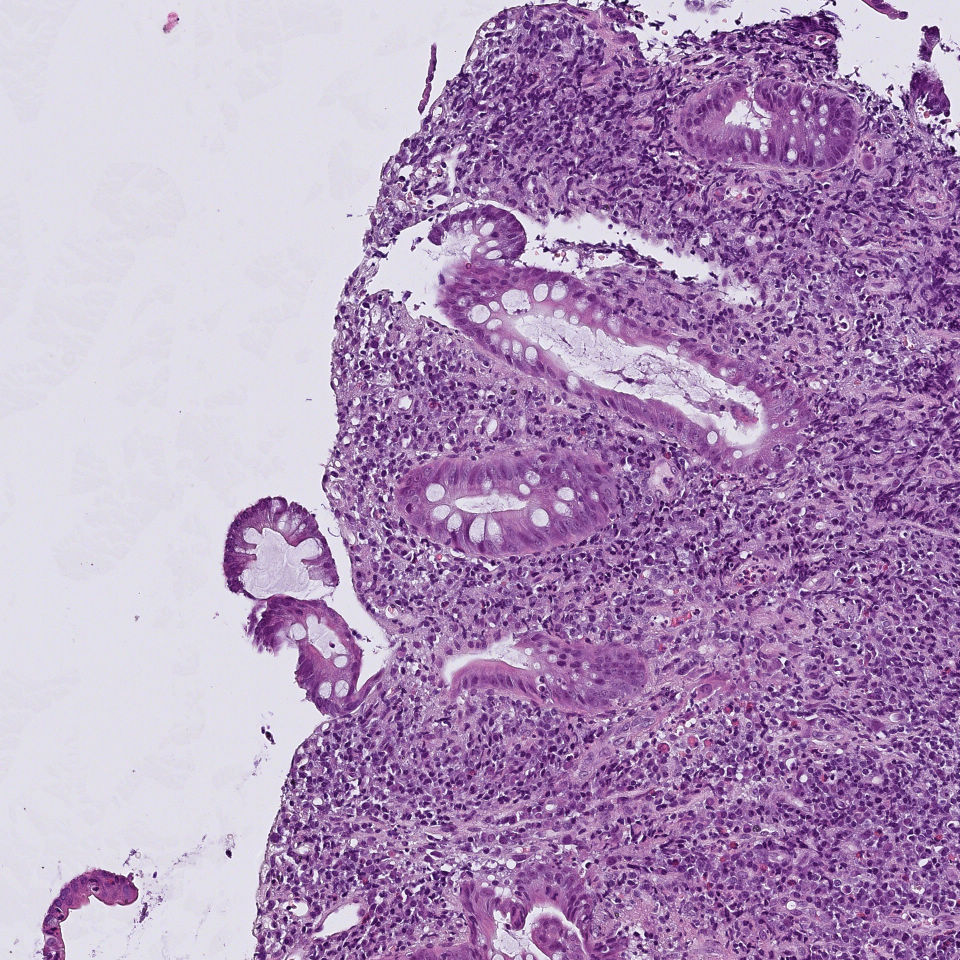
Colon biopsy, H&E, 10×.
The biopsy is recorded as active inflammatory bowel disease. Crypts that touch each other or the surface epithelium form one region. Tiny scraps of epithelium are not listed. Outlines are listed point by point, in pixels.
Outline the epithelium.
677,123 693,153 789,170 835,167 858,130 846,97 757,77 731,77 704,90
861,0 894,19 902,20 908,15 904,10 897,10 891,3 884,0
917,69 911,77 912,95 918,99 930,113 934,115 948,113 951,109 951,105 946,96 942,82 929,69
936,26 928,25 921,32 920,54 925,60 930,58 934,44 940,36 940,30
432,228 435,246 477,240 439,278 440,310 521,382 628,415 725,473 765,477 791,460 810,411 781,375 625,315 567,273 521,265 528,239 506,210 472,207; excluding 504,296 518,292 527,297 532,310 546,311 552,317 561,313 571,324 633,347 650,346 673,354 716,379 743,388 762,407 764,434 755,445 732,443 709,419 701,424 661,400 641,399 596,385 563,366 510,324
231,524 224,547 223,567 227,581 236,593 246,591 245,573 256,560 253,552 256,544 249,540 249,533 262,534 265,530 278,533 295,548 313,542 317,552 304,560 310,576 331,588 338,584 340,579 327,540 313,515 299,504 282,497 268,497 241,512
614,481 602,463 568,452 439,459 406,476 396,501 446,547 498,557 587,536 614,506
272,596 261,613 253,646 271,654 284,645 296,649 296,681 323,713 341,716 356,709 375,681 358,685 363,654 346,621 320,599
451,687 458,695 499,691 597,712 615,701 637,697 650,677 643,660 629,647 564,644 529,631 513,636 519,652 518,667 503,661 477,660 453,675
129,876 96,869 69,882 54,900 44,919 43,959 66,959 61,924 71,911 88,904 91,896 106,905 126,906 135,901 139,892
633,959 622,937 595,940 594,907 582,880 567,867 530,864 521,871 509,895 482,885 462,888 461,902 469,925 465,943 379,959 540,959 526,949 508,955 496,947 501,922 505,930 519,931 534,908 549,907 574,924 582,936 579,938 558,916 542,914 534,922 531,941 547,959
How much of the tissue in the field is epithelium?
About 15%.